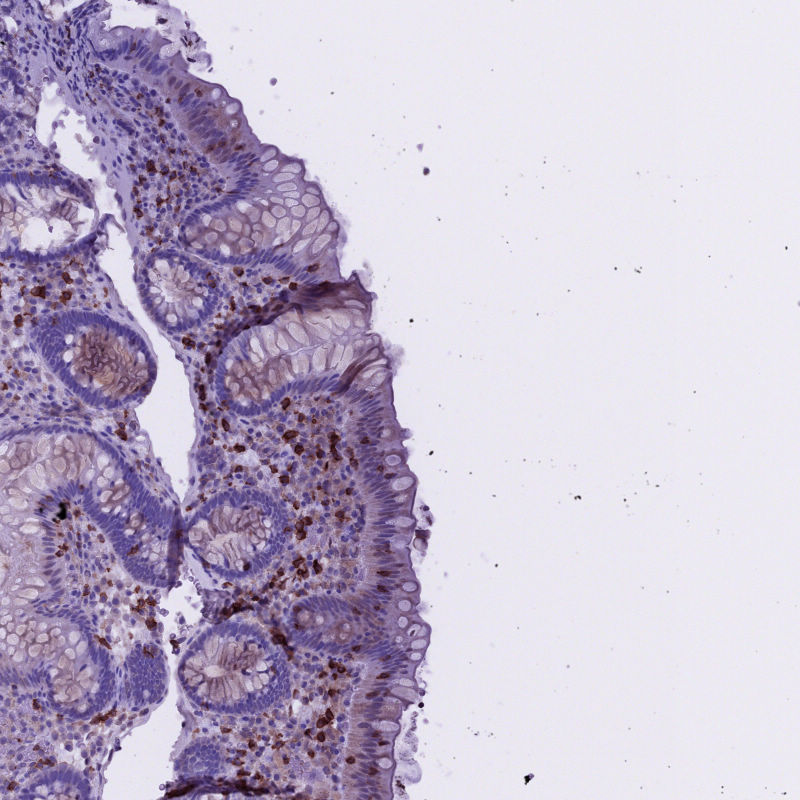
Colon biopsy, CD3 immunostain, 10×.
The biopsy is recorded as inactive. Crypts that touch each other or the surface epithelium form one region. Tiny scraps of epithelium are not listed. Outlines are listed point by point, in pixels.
Epithelium:
(0, 104) (0, 147) (2, 147) (15, 138) (18, 130) (18, 122) (11, 112)
(82, 0) (75, 9) (87, 12) (84, 38) (92, 56) (140, 76) (163, 95) (193, 144) (227, 179) (223, 197) (183, 220) (183, 245) (221, 265) (261, 268) (294, 288) (291, 303) (250, 320) (220, 346) (217, 399) (246, 418) (268, 414) (289, 395) (348, 409) (347, 451) (365, 501) (366, 576) (356, 594) (313, 595) (296, 603) (287, 633) (304, 649) (365, 665) (351, 711) (343, 799) (392, 799) (404, 713) (420, 694) (417, 672) (431, 639) (412, 561) (418, 479) (394, 405) (397, 357) (373, 330) (372, 296) (356, 277) (341, 273) (343, 228) (305, 163) (259, 139) (240, 101) (220, 83) (194, 75) (168, 36) (109, 25) (106, 0)
(0, 172) (1, 261) (39, 266) (110, 249) (109, 227) (119, 223) (112, 213) (101, 213) (85, 181) (52, 171); excluding (23, 244) (23, 234) (30, 219) (42, 220) (49, 226) (54, 221) (63, 221) (69, 226) (65, 237) (59, 242) (52, 241) (47, 246) (40, 245) (33, 249)
(153, 250) (135, 276) (144, 310) (168, 334) (200, 328) (214, 315) (223, 293) (217, 275) (176, 249)
(33, 322) (28, 339) (45, 367) (90, 406) (126, 409) (141, 404) (152, 390) (155, 356) (129, 325) (87, 310) (57, 312)
(0, 691) (40, 688) (73, 720) (92, 719) (116, 697) (109, 653) (89, 619) (60, 601) (60, 518) (69, 508) (100, 528) (132, 578) (167, 592) (187, 550) (231, 583) (265, 572) (292, 537) (287, 506) (259, 489) (230, 489) (186, 519) (97, 433) (0, 424)
(180, 660) (181, 687) (206, 710) (238, 717) (275, 711) (291, 699) (291, 670) (275, 641) (255, 623) (217, 624)
(95, 799) (88, 779) (68, 765) (43, 773) (16, 799)
(154, 645) (137, 647) (123, 664) (122, 697) (126, 705) (153, 706) (164, 699) (169, 672) (162, 652)
(160, 799) (265, 799) (237, 781) (227, 785) (215, 782) (223, 771) (225, 752) (208, 737) (197, 738) (179, 753) (174, 762) (177, 786)
Epithelium makes up about 55% of the tissue, in 10 regions, 6 cut by the border.